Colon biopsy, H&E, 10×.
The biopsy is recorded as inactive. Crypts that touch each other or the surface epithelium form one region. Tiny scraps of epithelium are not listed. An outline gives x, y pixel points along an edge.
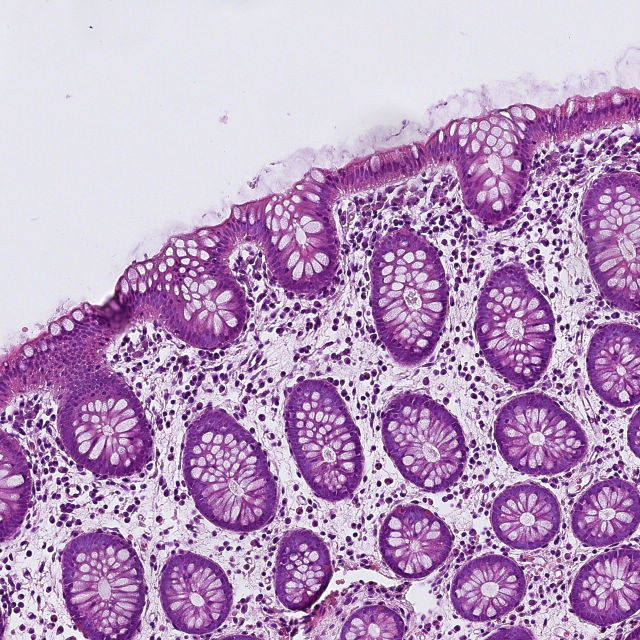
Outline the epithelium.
(639, 90) (616, 86) (552, 108) (519, 102) (458, 118) (424, 141) (378, 150) (343, 167) (313, 167) (283, 194) (232, 206) (222, 222) (177, 235) (156, 255) (134, 262) (102, 304) (83, 303) (0, 361) (0, 418) (18, 395) (59, 388) (58, 430) (77, 464) (111, 478) (138, 473) (151, 458) (152, 428) (138, 398) (105, 361) (130, 325) (157, 319) (201, 349) (232, 342) (249, 313) (230, 268) (238, 246) (259, 246) (285, 289) (322, 291) (340, 262) (339, 199) (428, 168) (452, 167) (468, 210) (491, 225) (519, 208) (542, 144) (639, 123)
(401, 230) (382, 240) (370, 262) (370, 306) (380, 338) (394, 360) (411, 367) (429, 357) (439, 343) (450, 309) (450, 288) (436, 248)
(616, 173) (602, 177) (591, 186) (583, 199) (579, 222) (588, 265) (602, 294) (617, 307) (639, 312) (639, 178)
(307, 379) (292, 389) (283, 414) (290, 451) (318, 497) (343, 501) (364, 474) (361, 436) (337, 389) (323, 379)
(507, 265) (494, 271) (480, 291) (474, 330) (491, 367) (524, 386) (538, 380) (551, 361) (556, 321) (525, 270)
(612, 323) (600, 328) (589, 343) (586, 369) (596, 393) (623, 409) (639, 403) (639, 330) (627, 323)
(0, 426) (0, 542) (21, 527) (32, 503) (33, 480) (29, 463) (18, 442)
(208, 410) (186, 433) (183, 476) (198, 510) (220, 528) (241, 534) (258, 530) (272, 519) (280, 500) (268, 459) (233, 417) (221, 409)
(404, 505) (383, 522) (379, 550) (395, 574) (414, 581) (427, 577) (447, 560) (454, 539) (437, 514) (421, 506)
(400, 394) (382, 416) (384, 447) (406, 481) (428, 493) (443, 492) (466, 467) (469, 452) (462, 425) (430, 397)
(507, 488) (494, 501) (490, 514) (497, 537) (516, 550) (545, 547) (561, 527) (559, 502) (552, 492) (537, 483) (518, 483)
(507, 403) (497, 415) (494, 437) (499, 452) (514, 469) (526, 475) (551, 476) (570, 470) (584, 459) (589, 443) (583, 429) (553, 399) (531, 393)
(631, 483) (609, 478) (596, 482) (581, 496) (571, 514) (571, 526) (582, 543) (597, 548) (609, 546) (636, 531) (639, 493)
(639, 408) (631, 418) (627, 431) (627, 441) (632, 452) (638, 458) (639, 458)
(85, 533) (62, 554) (65, 606) (75, 626) (90, 639) (134, 639) (148, 593) (141, 560) (120, 536)
(184, 552) (167, 562) (159, 595) (171, 623) (182, 632) (199, 636) (217, 629) (229, 616) (234, 590) (218, 564) (200, 554)
(299, 529) (290, 532) (279, 544) (274, 586) (285, 607) (294, 612) (305, 612) (327, 589) (334, 571) (325, 542) (311, 531)
(406, 626) (393, 608) (382, 604) (367, 605) (356, 610) (344, 623) (339, 639) (403, 639)
(507, 556) (485, 554) (456, 575) (450, 598) (461, 617) (485, 624) (500, 619) (521, 603) (527, 582) (522, 568)
(535, 639) (523, 627) (504, 628) (486, 639)
(639, 550) (614, 549) (581, 568) (570, 595) (572, 609) (580, 619) (606, 627) (639, 610)
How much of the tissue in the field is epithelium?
About 50%.